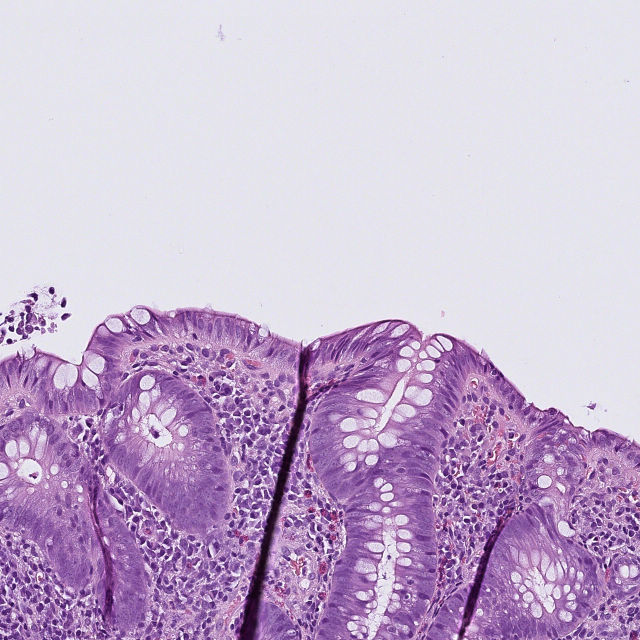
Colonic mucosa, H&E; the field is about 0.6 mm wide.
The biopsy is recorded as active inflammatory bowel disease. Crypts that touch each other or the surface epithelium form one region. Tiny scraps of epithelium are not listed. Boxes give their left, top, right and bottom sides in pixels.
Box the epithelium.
left=0, top=307, right=639, bottom=639
left=238, top=590, right=302, bottom=639
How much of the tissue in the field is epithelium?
About 55%.